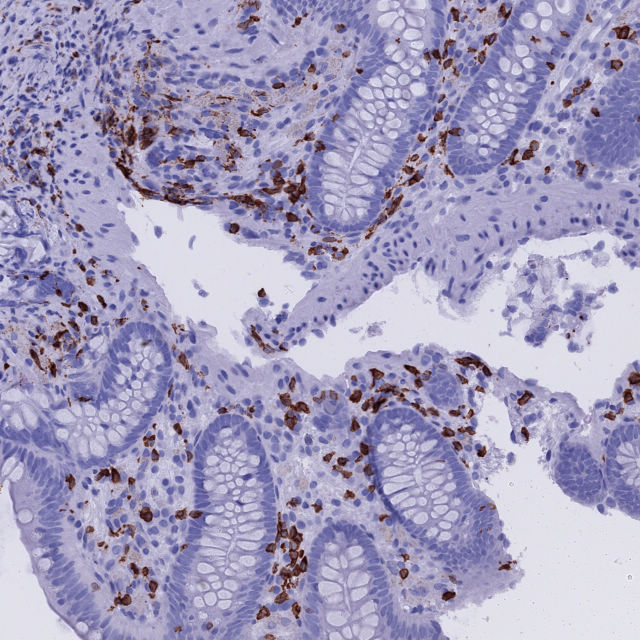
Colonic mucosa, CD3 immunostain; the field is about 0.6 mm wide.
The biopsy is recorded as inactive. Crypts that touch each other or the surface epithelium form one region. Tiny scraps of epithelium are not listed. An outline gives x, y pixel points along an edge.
Epithelium makes up about 40% of the tissue, in 11 regions, 8 cut by the border.
Epithelium:
(266, 0) (268, 26) (286, 45) (332, 32) (359, 46) (348, 86) (314, 145) (305, 199) (330, 233) (367, 232) (432, 117) (447, 0)
(599, 0) (518, 1) (444, 133) (453, 174) (471, 181) (510, 158)
(639, 50) (601, 88) (575, 147) (596, 170) (622, 171) (639, 161)
(0, 192) (0, 263) (29, 270) (44, 266) (52, 254) (45, 229) (31, 222) (17, 198)
(0, 377) (0, 489) (51, 611) (79, 639) (260, 639) (255, 629) (280, 544) (279, 490) (255, 426) (227, 412) (201, 435) (182, 542) (160, 609) (141, 625) (92, 578) (71, 505) (80, 472) (113, 464) (155, 422) (174, 382) (169, 337) (151, 322) (127, 323) (99, 359) (66, 373) (64, 396) (26, 365)
(79, 291) (76, 284) (68, 278) (46, 273) (7, 289) (0, 298) (0, 307) (41, 307) (53, 302) (76, 307)
(428, 368) (424, 372) (421, 386) (427, 398) (441, 408) (456, 408) (462, 405) (465, 401) (464, 387) (447, 364) (437, 364)
(327, 390) (319, 395) (315, 403) (313, 424) (317, 434) (328, 440) (341, 440) (352, 423) (352, 412) (344, 397) (333, 390)
(380, 412) (366, 429) (361, 450) (390, 518) (459, 592) (501, 591) (516, 562) (494, 500) (474, 484) (452, 442) (434, 424) (404, 406)
(563, 439) (553, 464) (553, 478) (563, 494) (583, 507) (606, 506) (639, 522) (639, 423) (619, 424) (600, 448) (581, 436)
(312, 540) (301, 617) (290, 639) (450, 639) (436, 614) (404, 607) (379, 548) (360, 524) (339, 518)